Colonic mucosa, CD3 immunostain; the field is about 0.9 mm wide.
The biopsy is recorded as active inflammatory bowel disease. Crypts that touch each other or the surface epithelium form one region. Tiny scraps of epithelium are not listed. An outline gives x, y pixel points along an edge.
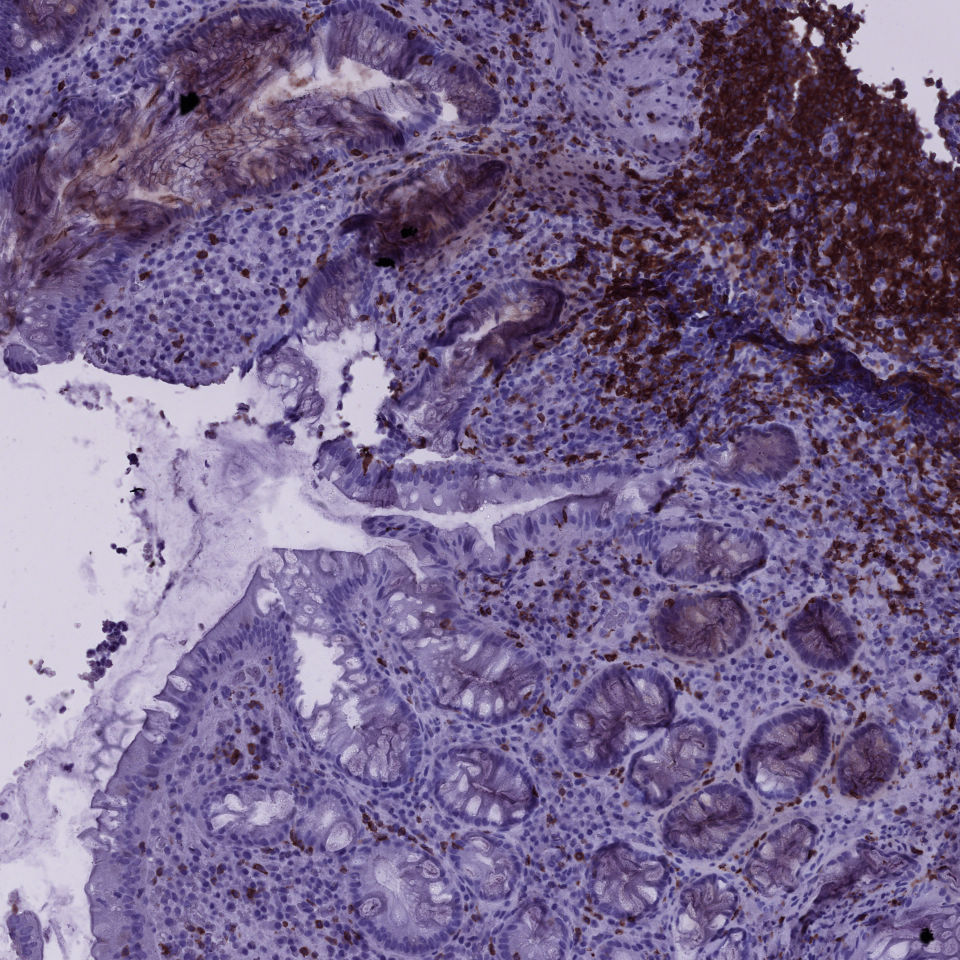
Epithelium:
502,96 370,0 238,5 155,48 125,93 74,94 0,173 7,373 72,362 164,233 405,151 446,105 488,125; excluding 308,88 310,84 317,80 318,72 323,65 328,73 336,78 342,76 342,70 345,64 351,63 356,67 358,74 363,80 371,78 374,72 378,72 390,80 390,83 386,87 376,87 358,93 353,90 353,85 350,82 346,85 344,90 338,90 333,83 312,89
0,101 19,82 66,54 105,0 0,0
501,160 437,154 365,196 362,210 341,225 330,254 313,268 298,314 257,346 256,381 275,395 281,413 272,428 320,420 327,411 311,348 356,332 372,335 376,352 389,345 394,321 375,296 380,274 430,256 484,215 505,181
552,286 528,279 498,283 450,320 418,383 395,400 408,448 457,448 482,385 558,318 563,302
767,539 751,527 670,517 661,473 631,462 522,471 483,460 394,463 344,437 323,441 316,477 370,511 360,528 381,544 274,547 139,717 113,705 83,723 98,745 83,777 94,791 93,824 80,835 91,856 91,959 159,959 147,842 165,779 217,681 239,679 247,666 261,670 317,759 362,786 395,790 421,768 426,742 418,715 365,647 354,618 360,604 372,605 438,710 502,727 541,702 547,667 519,638 464,610 460,569 502,575 524,553 594,536 644,558 665,580 728,587 766,566; excluding 300,637 319,641 327,648 336,651 333,664 338,670 338,677 332,684 330,697 326,702 316,701 310,708 307,705 304,683 300,677 302,667 298,641; excluding 530,506 526,510 515,511 505,518 494,523 490,528 489,535 487,535 479,527 469,522 460,523 453,527 447,527 444,525 439,525 429,521 427,519 429,516 434,517 448,517 459,515 470,516 478,513 483,508 486,507 507,508 522,505 529,505
802,449 786,425 737,425 706,450 696,470 724,485 765,490 782,483 798,467
753,620 734,591 708,591 670,599 659,609 654,627 662,647 673,656 710,660 741,648
815,599 788,622 787,639 805,664 822,671 842,671 856,656 859,631 841,608 825,599
457,745 434,761 433,796 450,816 470,825 493,826 495,833 465,833 452,844 449,858 460,879 481,899 501,903 513,895 522,871 514,846 502,834 533,815 539,803 537,787 513,759 484,746
614,665 584,688 562,719 562,758 570,769 605,774 631,754 626,797 634,806 658,810 702,778 715,761 719,737 705,718 675,718 676,696 663,674
818,707 787,711 751,735 744,750 745,775 759,797 793,802 817,782 831,751 829,717
883,721 857,727 836,755 836,784 850,799 875,796 893,779 902,762 903,746
195,802 194,821 224,847 274,849 291,841 335,861 353,917 387,951 426,955 462,924 461,897 443,862 421,844 368,835 350,799 333,786 305,791 247,780 207,788
603,846 586,871 590,903 602,914 633,923 656,913 669,883 668,862 623,841
745,791 717,783 690,796 663,823 661,837 666,846 692,861 723,858 753,823 753,802
694,880 680,894 672,915 680,947 687,953 701,953 722,943 714,959 753,959 753,935 741,922 739,887 717,872
807,817 789,820 771,832 752,853 748,872 763,894 776,895 787,891 799,871 817,853 820,829
924,867 906,853 859,843 830,865 815,903 825,906 839,902 854,889 878,881 907,882 917,879 924,872
16,900 6,919 13,948 19,959 43,959 45,931 36,914 23,909
497,940 501,959 565,959 570,932 543,900 531,898 515,910
597,954 597,959 654,959 642,946 625,937 611,939
959,903 921,898 876,916 831,959 959,959
Epithelium makes up about 40% of the tissue, in 22 regions, 8 cut by the border.